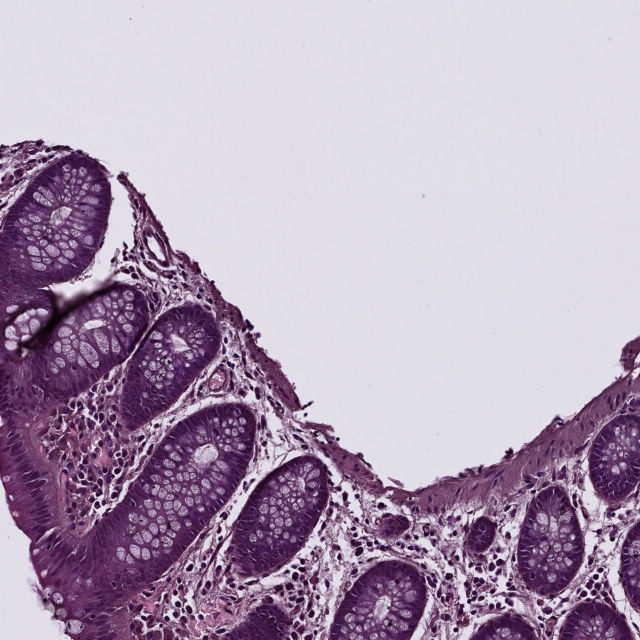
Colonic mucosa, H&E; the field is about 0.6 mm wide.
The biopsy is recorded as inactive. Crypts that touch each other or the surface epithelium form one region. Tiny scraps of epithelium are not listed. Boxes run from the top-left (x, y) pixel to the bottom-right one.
Epithelium makes up about 50% of the tissue, in 11 regions, 7 cut by the border.
Epithelium:
(0, 154) to (257, 639)
(230, 455) to (331, 578)
(517, 486) to (586, 596)
(588, 414) to (639, 504)
(222, 601) to (291, 639)
(329, 561) to (428, 639)
(379, 514) to (410, 539)
(464, 516) to (497, 552)
(470, 615) to (538, 639)
(558, 602) to (634, 639)
(619, 521) to (639, 610)